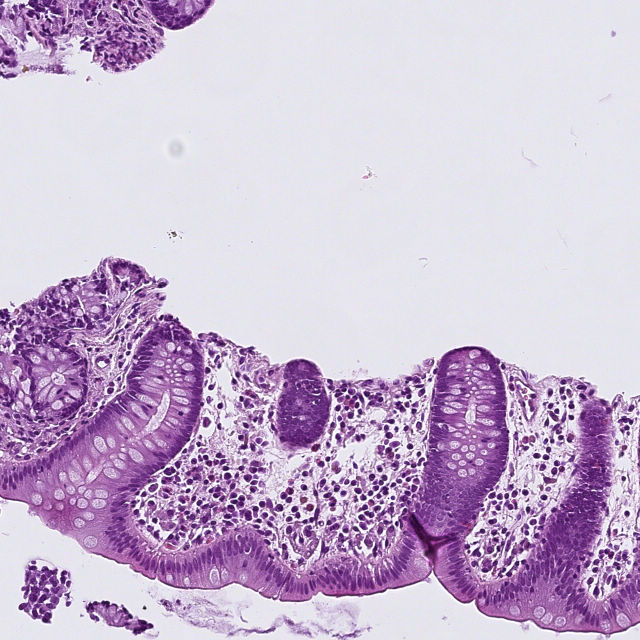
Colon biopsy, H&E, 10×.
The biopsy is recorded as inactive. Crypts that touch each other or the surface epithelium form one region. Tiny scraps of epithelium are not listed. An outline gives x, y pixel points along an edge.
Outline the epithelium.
0,0 1,66 11,69 18,66 17,53 7,43 6,35 24,44 29,37 34,38 46,49 57,46 57,38 66,29 67,10 57,0 27,0 25,3
143,0 161,24 175,31 200,19 215,0
0,457 2,498 25,503 86,550 176,589 238,584 299,603 318,593 368,596 432,574 458,601 473,602 493,618 607,636 639,623 639,543 631,577 608,598 593,598 582,581 613,476 612,410 603,399 583,407 572,483 519,571 482,581 470,567 466,539 506,468 510,444 500,365 479,346 451,350 438,365 419,498 399,541 377,561 335,556 298,571 248,530 180,553 157,547 135,526 137,495 190,440 204,403 203,356 177,326 158,327 141,341 125,391 72,437 29,462
143,270 115,259 104,272 66,282 16,328 12,346 0,347 0,399 52,421 77,412 87,399 90,368 84,355 68,344 69,334 117,314 144,284
303,359 286,366 284,390 277,407 276,434 283,447 293,452 308,447 323,435 331,413 319,370
85,607 86,612 95,622 102,618 111,627 124,628 134,635 143,634 153,628 151,623 136,618 125,607 120,607 107,600 90,602
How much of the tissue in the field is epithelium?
About 45%.